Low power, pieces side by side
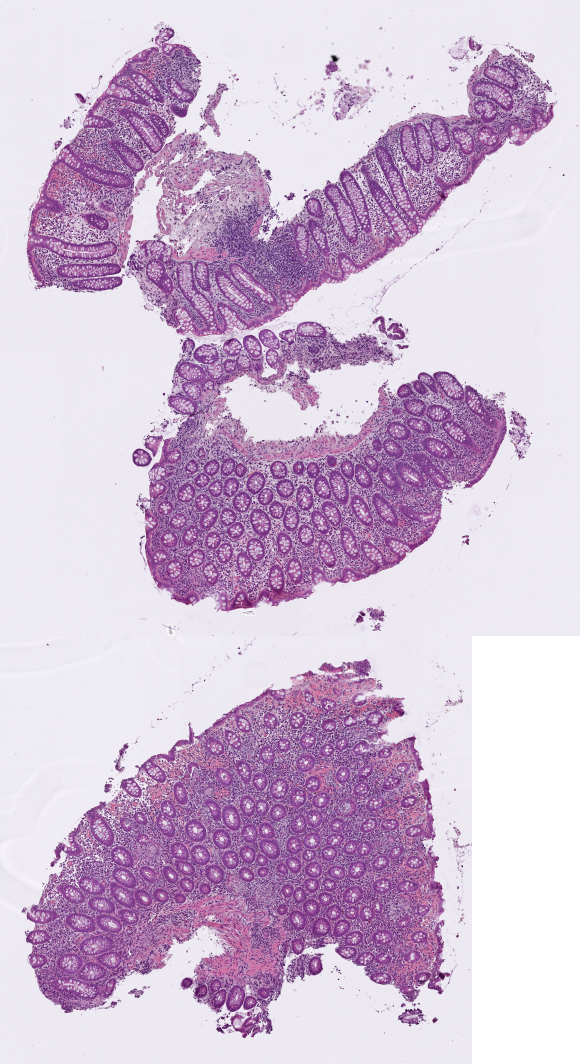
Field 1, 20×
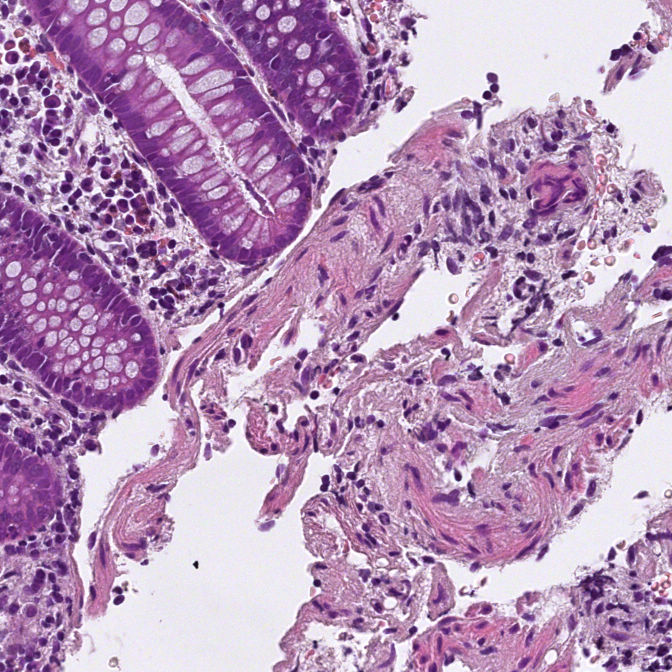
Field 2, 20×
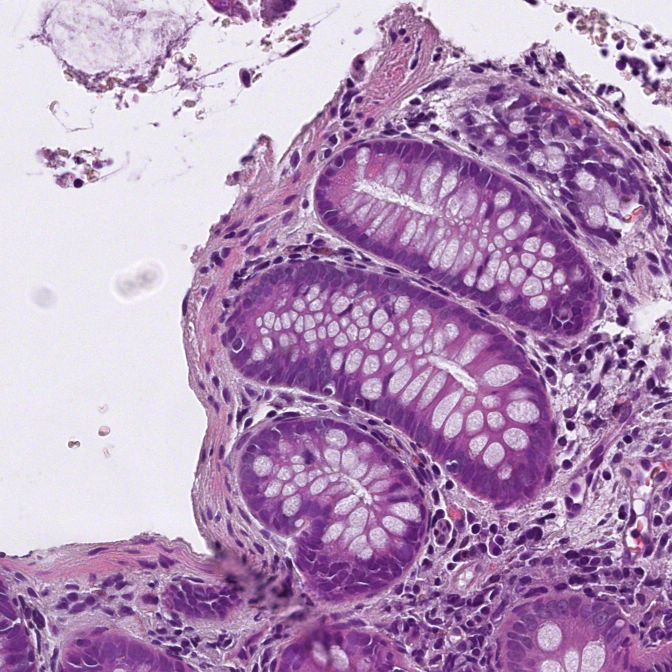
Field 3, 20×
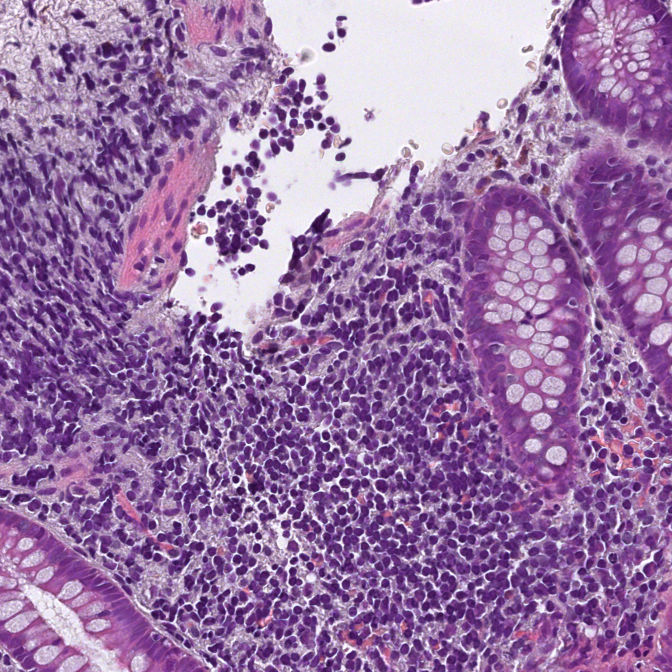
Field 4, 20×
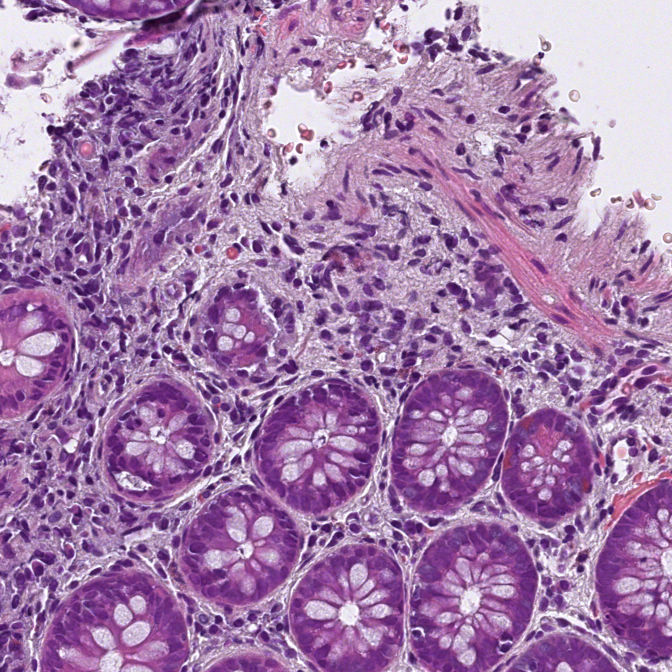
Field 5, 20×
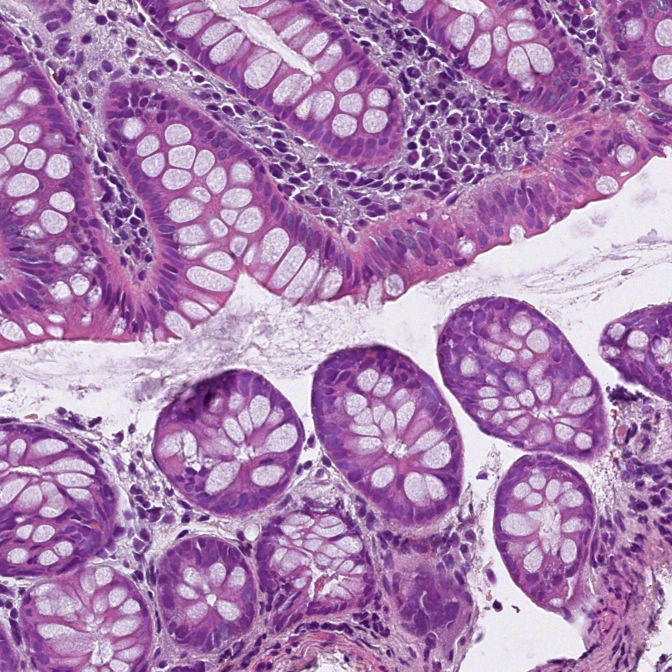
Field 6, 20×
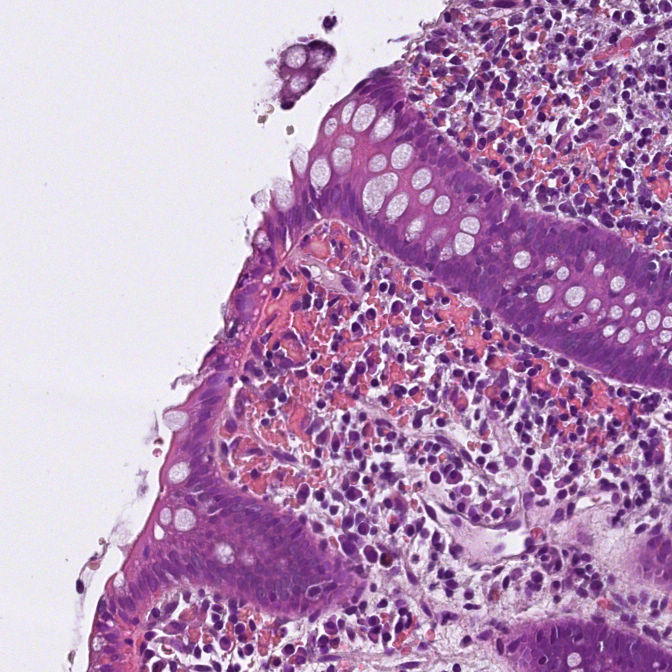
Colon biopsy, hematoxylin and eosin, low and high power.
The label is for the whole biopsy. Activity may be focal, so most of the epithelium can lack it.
Inactive: the epithelium is free of neutrophils.